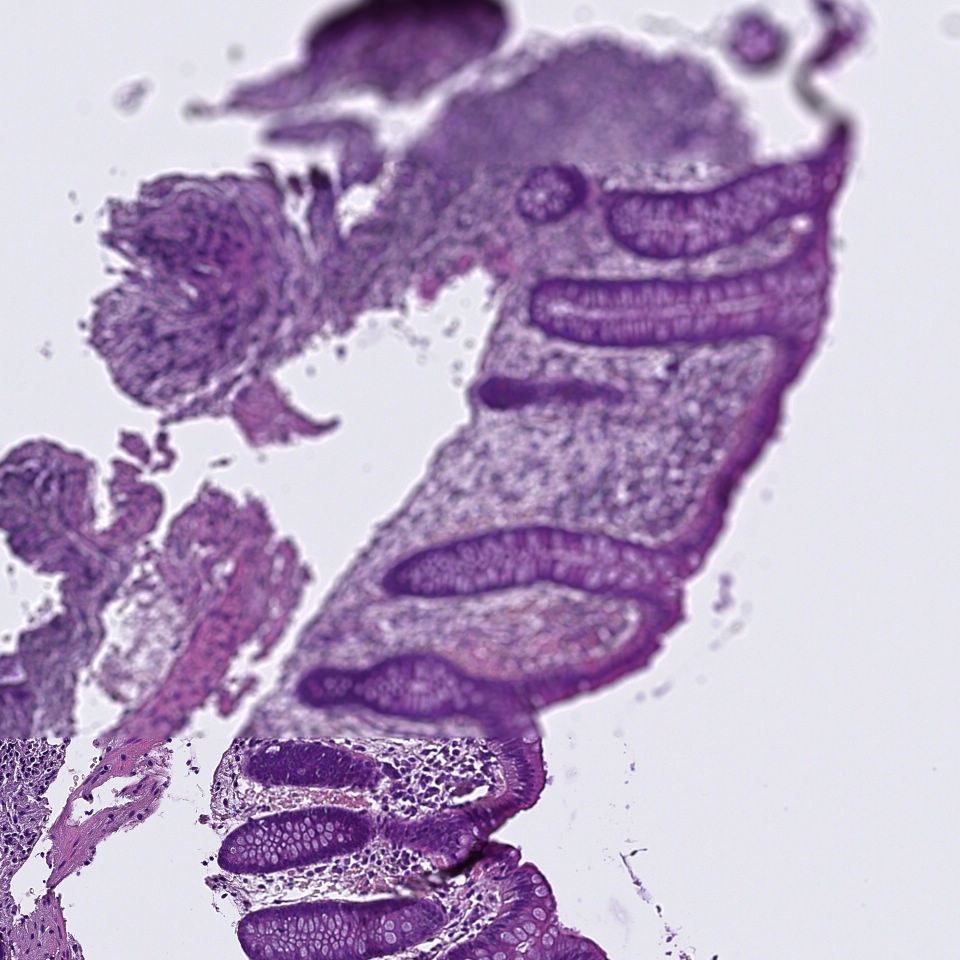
Colonic mucosa, H&E; the field is about 0.9 mm wide.
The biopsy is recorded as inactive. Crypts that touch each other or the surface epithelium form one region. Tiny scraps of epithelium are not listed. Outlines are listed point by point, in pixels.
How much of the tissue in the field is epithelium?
About 25%.
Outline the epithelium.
847,120 837,118 822,146 792,165 752,168 715,189 621,189 602,204 612,241 643,259 696,261 774,228 789,232 785,256 710,276 552,275 527,293 526,312 535,329 584,348 718,349 750,340 768,346 759,383 742,399 743,409 730,424 734,433 695,500 695,513 674,538 647,545 599,527 492,527 402,554 386,566 380,582 392,600 471,601 537,587 578,591 631,608 636,614 631,634 611,653 521,674 486,674 428,646 390,653 368,666 321,663 307,670 295,686 303,705 343,715 475,728 496,754 502,780 489,795 449,816 375,821 363,812 305,807 252,819 223,842 218,854 223,869 246,876 296,869 361,850 380,835 432,856 448,876 482,873 499,895 493,922 439,959 608,959 592,940 559,922 552,887 538,868 521,863 519,850 491,836 530,808 544,787 540,713 642,669 680,621 686,582 704,567 734,492 777,429 784,394 817,350 830,312 830,209 847,173 853,138
752,13 738,22 728,48 746,70 763,74 782,63 788,49 788,40 785,34 764,16
583,173 559,163 533,166 513,194 513,206 520,218 534,227 552,227 580,211 591,192
468,393 471,400 500,412 535,409 554,413 615,409 625,405 631,396 627,390 596,379 506,375 479,380
244,763 248,778 264,786 355,791 374,787 384,767 342,743 324,746 295,741 265,745
447,918 437,904 416,896 323,899 254,911 240,922 237,936 249,959 377,959 428,940